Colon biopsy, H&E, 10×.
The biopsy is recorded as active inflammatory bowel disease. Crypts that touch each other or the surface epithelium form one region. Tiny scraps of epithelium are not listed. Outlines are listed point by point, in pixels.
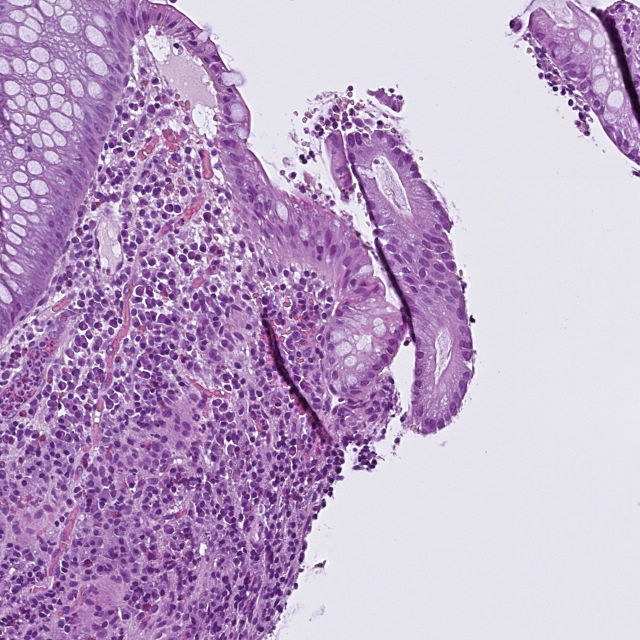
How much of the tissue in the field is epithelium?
About 35%.
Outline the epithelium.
0,0 0,345 34,308 65,252 134,47 153,28 197,57 213,84 224,178 246,238 273,270 310,266 334,286 338,306 323,363 329,389 352,403 363,399 409,334 411,417 424,435 452,422 474,375 471,320 448,237 452,222 400,140 366,130 333,133 325,142 342,194 358,191 385,284 352,226 270,180 250,149 248,106 227,80 215,44 184,14 149,0
372,93 373,96 381,104 387,106 397,113 401,111 404,104 404,99 401,95 389,95 383,88 378,89
537,9 529,18 530,31 573,80 611,141 639,166 638,89 615,21 602,11 591,15 569,0 571,26 559,25